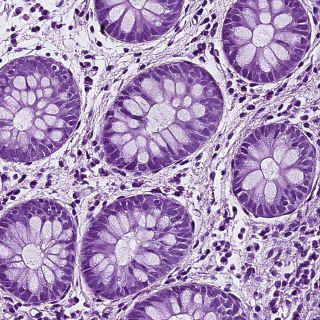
Colonic mucosa, H&E; the field is about 0.3 mm wide.
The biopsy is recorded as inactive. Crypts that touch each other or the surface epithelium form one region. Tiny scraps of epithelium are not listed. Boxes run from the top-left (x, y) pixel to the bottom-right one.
Epithelium:
(0, 56) to (83, 164)
(94, 0) to (185, 45)
(101, 60) to (225, 176)
(221, 0) to (312, 85)
(231, 122) to (317, 219)
(0, 198) to (78, 306)
(80, 194) to (196, 301)
(126, 283) to (249, 319)
Epithelium makes up about 55% of the tissue, in 8 regions, 5 cut by the border.